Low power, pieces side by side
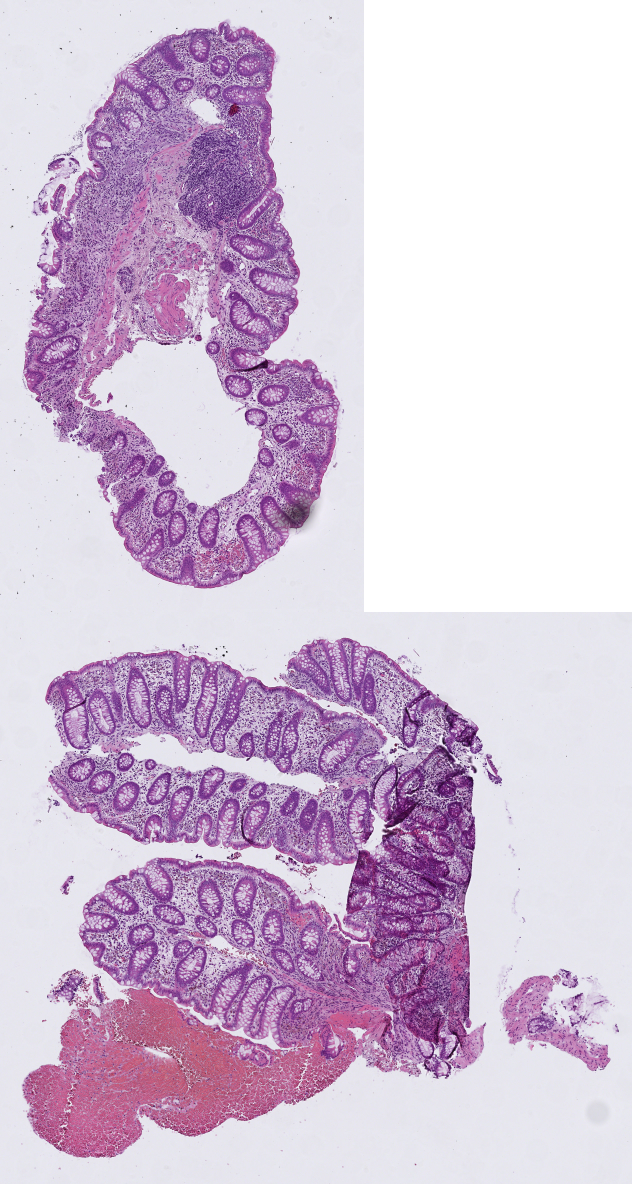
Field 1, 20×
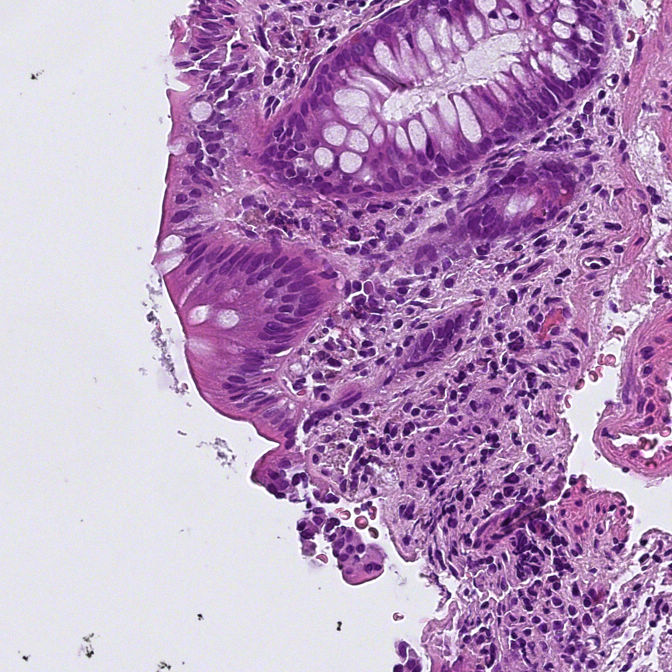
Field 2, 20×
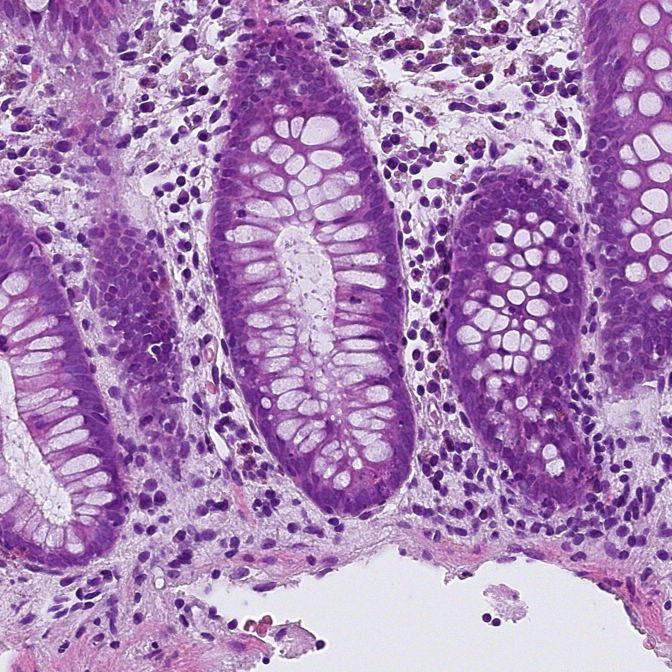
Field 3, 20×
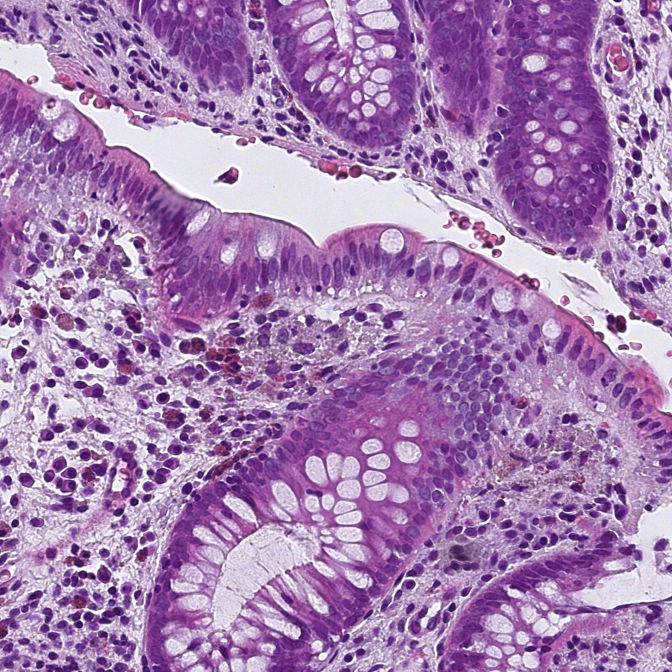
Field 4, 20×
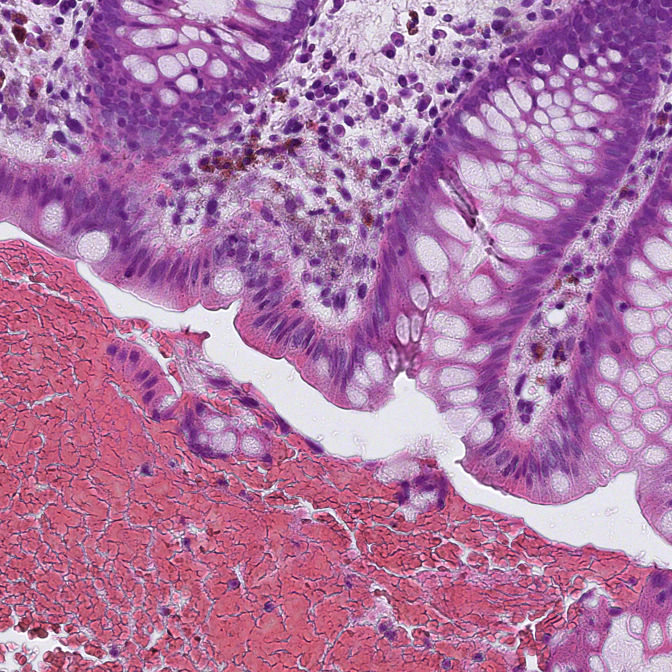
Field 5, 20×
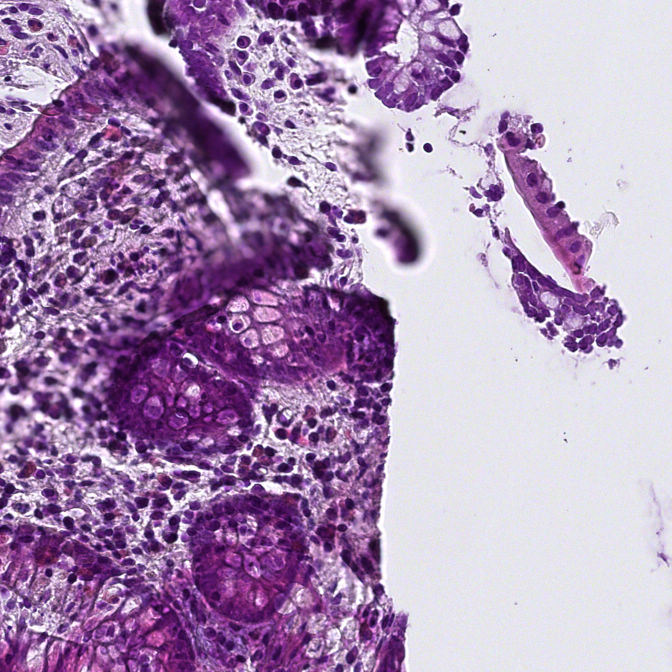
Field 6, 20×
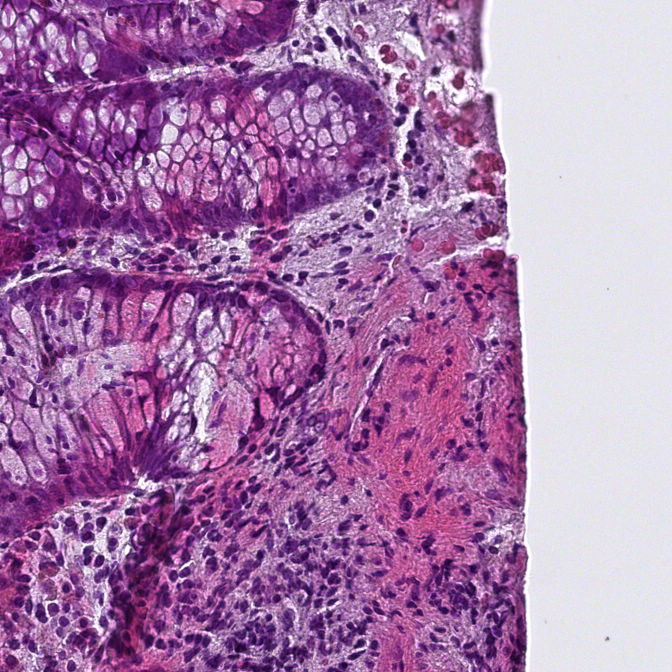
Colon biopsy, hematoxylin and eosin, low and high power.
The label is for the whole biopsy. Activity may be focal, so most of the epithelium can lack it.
Colonic mucosa without active inflammation.